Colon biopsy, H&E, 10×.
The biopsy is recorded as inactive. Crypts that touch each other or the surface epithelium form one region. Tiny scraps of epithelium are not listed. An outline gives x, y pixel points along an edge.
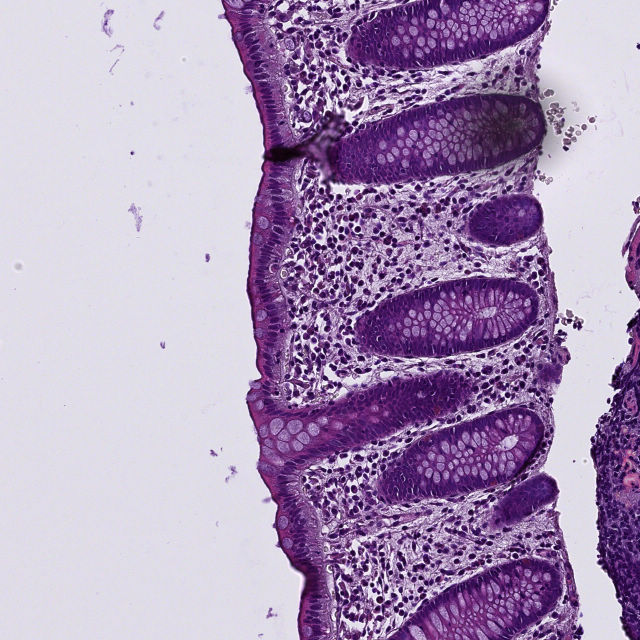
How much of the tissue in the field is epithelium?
About 45%.
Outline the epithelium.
(222, 0) (265, 148) (252, 211) (247, 279) (259, 376) (250, 384) (246, 403) (260, 446) (257, 468) (276, 505) (278, 544) (303, 578) (299, 639) (332, 639) (326, 550) (315, 510) (303, 493) (305, 470) (454, 411) (472, 389) (461, 374) (438, 371) (392, 378) (323, 405) (292, 408) (283, 401) (280, 378) (290, 325) (282, 264) (294, 229) (296, 177) (305, 142) (291, 128) (281, 58) (267, 26) (272, 0)
(548, 126) (540, 106) (525, 96) (473, 94) (375, 122) (328, 148) (321, 163) (349, 185) (488, 171) (536, 149)
(347, 51) (360, 63) (403, 71) (460, 64) (527, 39) (547, 19) (551, 1) (419, 0) (383, 10) (354, 29)
(543, 209) (535, 198) (526, 194) (496, 197) (481, 204) (471, 215) (468, 232) (486, 245) (516, 245) (527, 241) (540, 230)
(540, 300) (508, 278) (443, 281) (385, 300) (358, 322) (357, 340) (365, 352) (390, 357) (475, 353) (521, 336) (536, 322)
(543, 423) (536, 413) (514, 406) (428, 434) (382, 475) (378, 490) (388, 503) (399, 505) (506, 484) (544, 448)
(555, 480) (547, 474) (541, 474) (511, 490) (494, 508) (489, 518) (490, 525) (499, 530) (518, 524) (553, 502) (559, 493)
(562, 578) (542, 559) (498, 564) (429, 600) (388, 639) (515, 639) (556, 606)